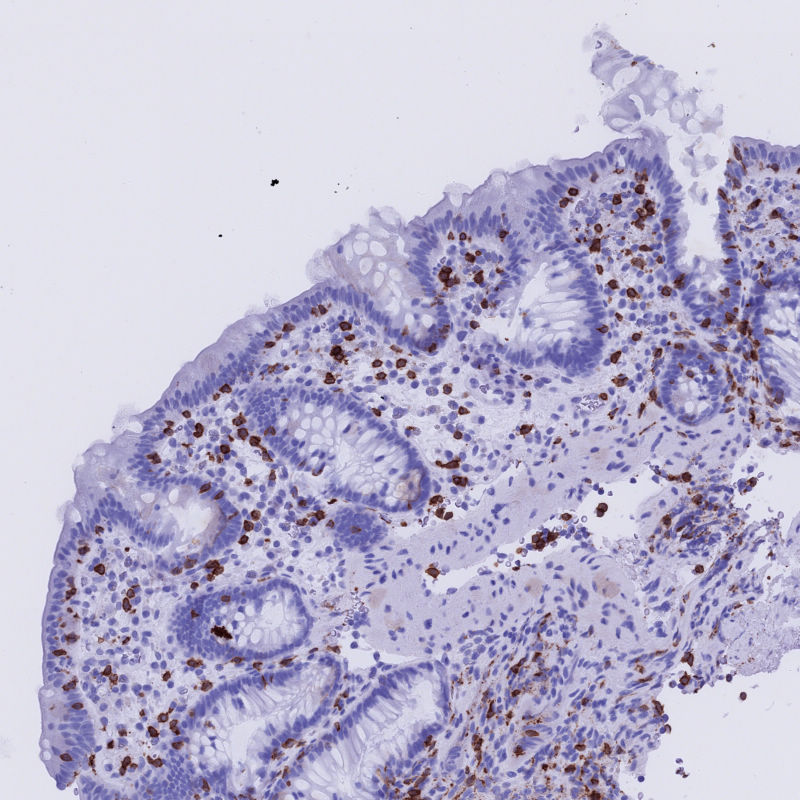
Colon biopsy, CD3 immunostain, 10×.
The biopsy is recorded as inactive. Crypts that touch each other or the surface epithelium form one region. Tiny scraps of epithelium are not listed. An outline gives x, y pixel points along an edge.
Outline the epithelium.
799,144 741,135 731,140 714,198 712,229 721,256 697,254 685,261 687,193 670,164 669,138 644,118 666,110 673,120 676,107 693,97 681,94 675,72 610,45 592,65 606,83 620,71 637,71 619,82 606,104 603,122 618,138 583,157 495,171 472,190 446,193 408,221 376,216 367,227 356,225 323,252 325,274 312,286 248,313 185,363 153,405 129,417 132,428 95,442 73,470 75,492 61,513 40,619 38,758 56,789 74,787 78,799 259,799 273,765 328,717 344,684 341,661 318,651 287,668 250,671 196,702 172,730 151,775 119,786 93,768 98,729 74,674 81,637 74,601 92,543 126,533 158,554 161,570 179,575 235,545 244,526 224,490 166,465 164,445 178,422 249,383 281,341 334,312 361,315 410,352 437,354 453,321 435,267 454,241 492,244 501,252 487,309 511,323 520,319 512,337 486,332 481,348 522,371 591,378 604,367 608,312 567,215 586,190 614,177 630,177 655,192 665,266 687,317 705,333 723,333 739,317 743,292 735,194 761,175 799,175; excluding 262,720 263,723 258,725 247,738 247,741 243,744 244,746 243,751 244,756 243,757 239,756 235,760 234,756 232,754 232,740 231,739 231,735 233,733 234,729 237,726 247,721 256,722; excluding 541,278 547,291 536,298 529,306 522,306 520,304 526,286 532,279
249,388 249,424 296,469 322,480 321,496 389,514 423,510 432,481 421,454 354,394 289,384
678,340 661,364 664,406 684,425 702,425 715,416 723,400 724,376 702,344
777,271 754,285 752,329 776,406 799,430 799,273
328,520 327,525 336,542 349,550 369,552 380,546 387,536 387,528 379,518 352,506 343,507
315,616 297,585 272,579 188,598 170,614 168,629 186,654 208,662 272,661 308,641
446,667 421,660 383,675 331,730 296,755 266,799 386,799 450,724
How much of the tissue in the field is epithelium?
About 40%.